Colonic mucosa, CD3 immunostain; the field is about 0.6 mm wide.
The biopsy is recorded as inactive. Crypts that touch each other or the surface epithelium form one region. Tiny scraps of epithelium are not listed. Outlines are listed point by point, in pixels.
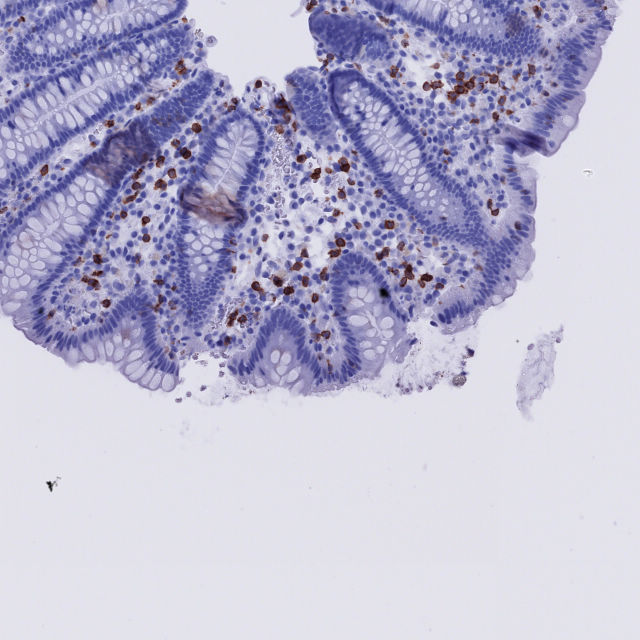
Epithelium makes up about 55% of the tissue, in 6 regions, 3 cut by the border.
Epithelium:
208,71 110,135 0,233 0,310 15,328 68,364 108,363 149,391 171,392 181,382 178,362 160,336 151,295 142,290 128,294 87,328 67,324 47,297 94,235 127,175 202,107 214,84
186,0 0,0 0,25 41,6 61,5 19,36 5,62 10,74 38,72 94,52 0,108 0,200 189,54 186,27 149,32 178,18
247,111 234,112 205,138 178,194 178,303 190,330 212,319 233,279 247,200 267,150 262,125
626,0 570,0 576,20 557,37 547,36 503,0 362,0 470,52 511,63 541,63 547,68 549,84 536,105 499,140 498,166 509,209 498,222 488,217 474,192 443,169 419,127 361,73 336,70 327,87 303,67 288,77 294,111 316,140 334,143 343,129 413,223 440,243 473,255 473,277 445,295 428,315 444,335 472,326 484,312 511,296 535,256 538,173 529,158 552,155 577,129 586,89 612,32 618,3
308,22 317,40 344,58 390,64 396,57 396,51 387,35 374,24 357,17 315,15
378,265 348,253 332,266 329,294 341,336 335,356 317,353 303,322 278,308 250,348 227,362 228,373 245,388 280,387 312,396 374,379 388,365 404,361 411,346 409,317